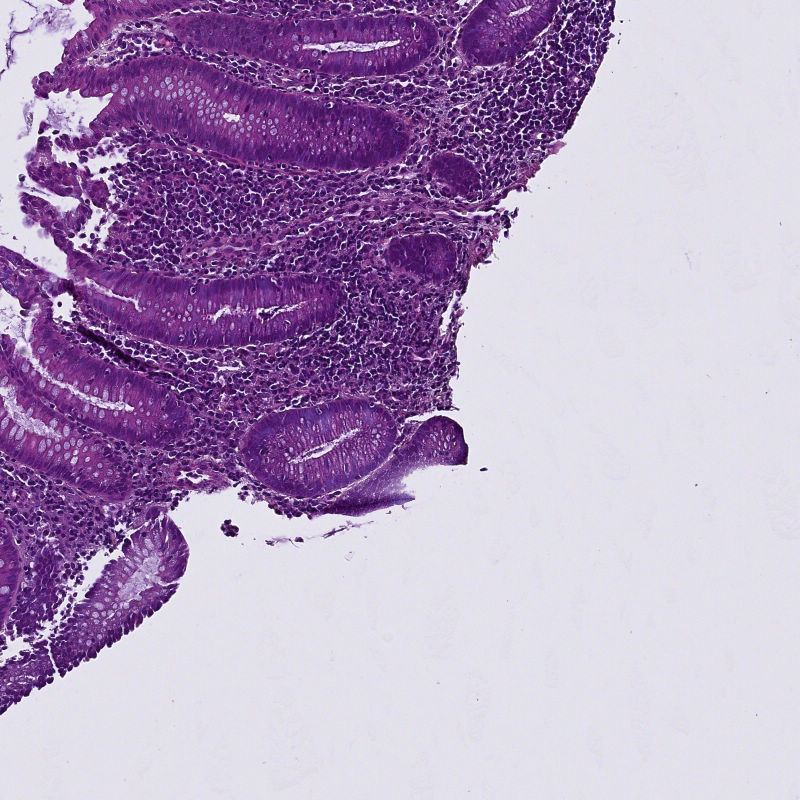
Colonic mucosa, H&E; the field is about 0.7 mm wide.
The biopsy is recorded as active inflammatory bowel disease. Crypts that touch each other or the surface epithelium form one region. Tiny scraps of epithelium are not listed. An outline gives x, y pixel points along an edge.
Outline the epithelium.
199,0 84,0 95,19 63,40 62,61 31,84 40,100 48,100 52,92 77,91 107,104 82,133 39,137 26,167 41,187 79,204 61,213 24,192 20,207 26,222 39,224 65,254 66,276 0,245 0,291 6,290 32,316 31,357 9,335 0,334 0,448 33,469 115,503 130,495 132,473 95,433 155,449 180,439 190,417 166,389 89,356 66,340 55,322 55,298 66,293 82,308 134,335 191,350 292,338 334,320 344,295 338,282 319,274 195,282 95,262 75,249 72,239 95,208 107,206 109,188 95,180 88,167 58,162 52,150 83,150 116,131 150,124 244,163 349,171 398,161 411,142 406,125 380,109 252,86 176,56 108,68 79,64 120,24
174,24 181,38 212,51 353,77 406,72 427,59 439,41 431,23 407,15 261,20 200,13
464,57 480,66 511,61 548,26 559,0 484,0 462,29
388,248 387,261 394,269 433,283 448,279 458,261 454,244 435,234 395,240
431,162 431,172 454,193 465,196 479,187 480,179 475,168 463,157 442,154
163,507 147,513 147,523 125,541 121,554 105,566 67,621 0,667 0,715 34,689 52,684 56,673 63,678 95,658 173,596 190,552
242,450 255,477 277,492 299,498 337,490 375,470 372,479 328,506 332,514 352,517 395,504 401,481 413,471 462,465 469,454 461,426 449,417 436,416 391,458 398,437 396,422 387,409 362,397 342,397 264,417 249,432
0,517 0,634 19,592 11,617 17,633 29,635 56,620 66,596 68,569 63,557 46,547 36,553 22,575 19,551
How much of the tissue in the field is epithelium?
About 45%.